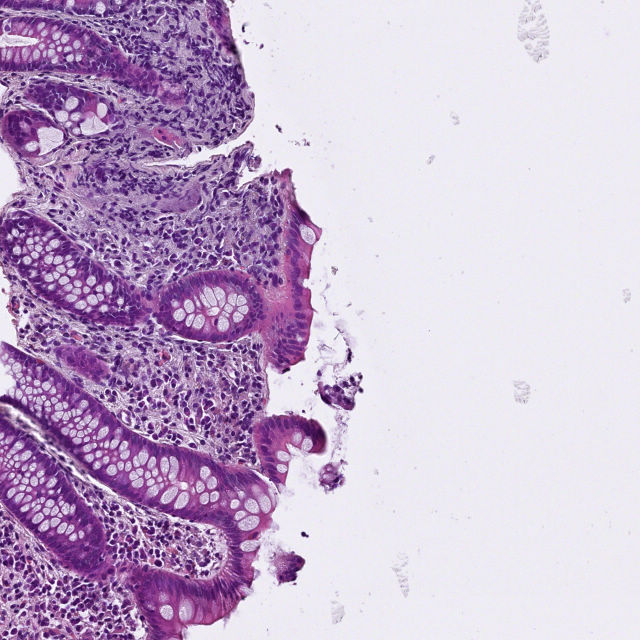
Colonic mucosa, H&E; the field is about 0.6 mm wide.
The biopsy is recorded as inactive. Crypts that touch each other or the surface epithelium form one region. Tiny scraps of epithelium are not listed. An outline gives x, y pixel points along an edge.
Epithelium:
0,19 0,73 96,76 175,105 185,100 151,69 135,65 85,27 52,17
0,10 42,11 99,19 126,12 139,0 0,0
114,105 96,92 49,81 26,92 26,99 36,108 11,112 1,124 1,133 19,157 39,159 44,154 42,130 59,131 65,143 86,139 85,125 89,121 106,126 114,122 117,116
203,0 209,22 225,51 231,53 234,46 229,9 224,0
0,227 7,260 38,294 80,321 130,327 151,311 148,292 87,257 42,217 21,214
322,229 293,200 285,225 285,291 278,299 269,300 240,273 199,272 171,284 157,307 160,322 176,335 214,344 260,333 266,362 278,372 288,371 303,360 310,338 312,292 304,281 310,277 312,254
3,343 0,362 8,367 14,385 0,396 0,402 20,411 93,478 122,497 177,518 211,525 224,537 227,558 210,579 186,580 145,567 131,573 126,582 133,586 146,619 146,639 186,639 190,626 207,626 228,617 251,593 256,577 252,563 257,560 262,534 272,521 294,457 289,447 305,456 322,454 328,443 322,427 298,415 265,418 254,436 260,460 257,474 141,436 48,363
55,353 69,368 94,382 100,382 107,375 107,368 99,358 82,347 65,346
317,385 317,393 328,406 339,406 348,412 354,409 356,405 355,399 345,393 345,390 351,386 349,382 344,380 333,386 322,383
0,410 1,502 64,566 92,578 100,576 109,560 97,517 61,467
330,462 322,468 318,478 319,485 326,492 331,492 342,486 345,481 345,477 339,470 339,465
304,558 293,551 275,553 273,555 273,564 276,569 275,573 278,583 294,582 297,579 298,572 303,568 306,562
Epithelium makes up about 45% of the tissue, in 12 regions, 7 cut by the border.